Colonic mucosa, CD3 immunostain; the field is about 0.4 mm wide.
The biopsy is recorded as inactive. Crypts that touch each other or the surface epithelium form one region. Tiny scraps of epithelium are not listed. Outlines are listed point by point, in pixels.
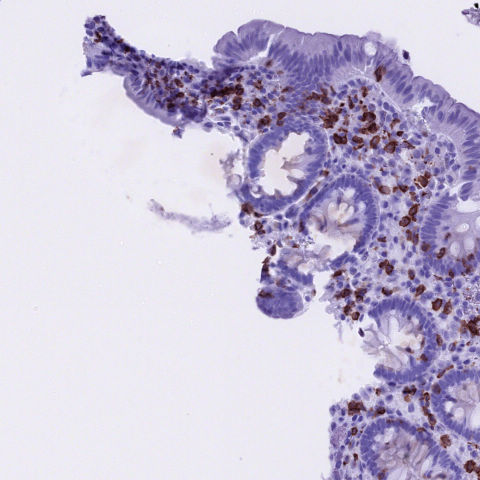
Epithelium makes up about 45% of the tissue, in 7 regions, 3 cut by the border.
Epithelium:
(83, 42) (86, 67) (80, 74) (81, 76) (98, 72) (122, 77) (122, 87) (126, 96) (139, 108) (166, 123) (175, 122) (177, 109) (157, 96) (148, 83) (133, 69) (112, 62) (110, 53) (105, 48) (93, 43)
(224, 34) (213, 48) (213, 65) (246, 62) (263, 53) (281, 83) (280, 119) (251, 147) (248, 175) (232, 188) (243, 209) (273, 213) (305, 194) (328, 158) (318, 113) (338, 82) (362, 72) (403, 108) (412, 110) (427, 100) (420, 114) (458, 152) (459, 188) (429, 208) (420, 231) (423, 260) (446, 276) (479, 267) (479, 113) (416, 75) (401, 59) (396, 40) (378, 32) (308, 33) (253, 19); excluding (306, 134) (307, 138) (304, 141) (302, 150) (290, 158) (285, 157) (282, 159) (281, 168) (286, 172) (286, 179) (294, 187) (288, 193) (277, 188) (272, 193) (266, 192) (259, 183) (259, 180) (265, 176) (264, 168) (267, 153) (269, 151) (278, 153) (283, 143) (291, 134) (297, 136)
(361, 180) (344, 175) (307, 200) (298, 221) (302, 244) (289, 245) (276, 262) (284, 278) (310, 287) (315, 272) (344, 266) (367, 244) (378, 207) (371, 189)
(263, 288) (257, 295) (256, 303) (260, 312) (270, 318) (290, 319) (306, 307) (293, 286) (279, 281) (273, 286)
(396, 296) (370, 306) (368, 316) (373, 322) (363, 330) (362, 347) (378, 359) (373, 370) (377, 378) (403, 384) (431, 366) (439, 354) (441, 336) (434, 319) (419, 304)
(450, 372) (433, 387) (432, 407) (449, 431) (479, 443) (479, 368)
(364, 429) (360, 453) (374, 479) (467, 479) (448, 451) (404, 418) (380, 418)